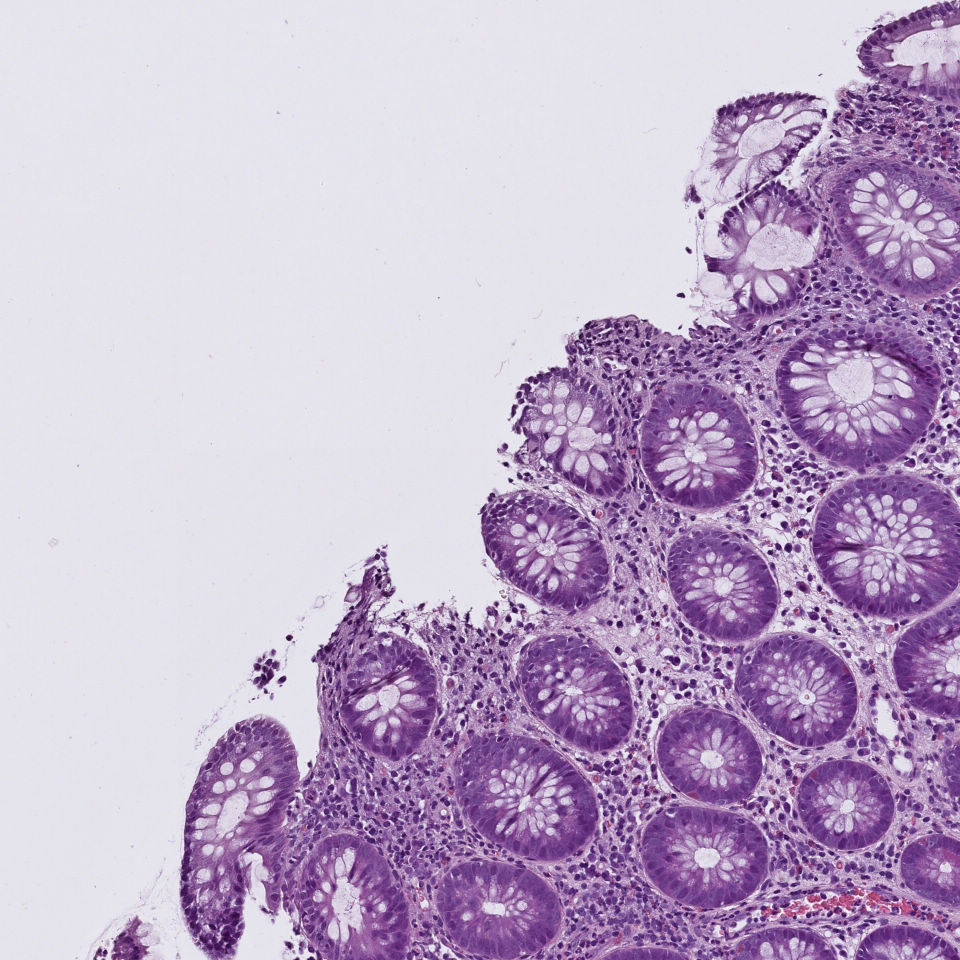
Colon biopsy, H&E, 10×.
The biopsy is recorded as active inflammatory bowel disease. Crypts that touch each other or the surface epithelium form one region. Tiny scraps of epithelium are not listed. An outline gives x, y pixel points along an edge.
Epithelium makes up about 50% of the tissue, in 26 regions, 13 cut by the border.
Epithelium:
(809, 93) (753, 95) (722, 107) (716, 116) (712, 132) (716, 144) (714, 166) (729, 172) (741, 160) (740, 141) (751, 127) (776, 120) (786, 124) (803, 114) (815, 117) (788, 128) (777, 144) (752, 157) (746, 173) (756, 172) (757, 181) (752, 191) (725, 213) (718, 229) (725, 254) (706, 257) (708, 270) (721, 276) (731, 291) (734, 308) (724, 311) (721, 317) (742, 331) (790, 311) (803, 297) (809, 280) (809, 263) (788, 269) (761, 269) (745, 261) (750, 242) (767, 226) (779, 226) (806, 239) (816, 229) (817, 217) (807, 190) (790, 188) (776, 180) (821, 131) (827, 114)
(959, 0) (939, 2) (880, 26) (859, 51) (862, 72) (884, 85) (959, 106) (959, 61) (932, 70) (927, 62) (915, 66) (896, 60) (896, 47) (908, 38) (958, 26)
(828, 181) (842, 241) (874, 281) (916, 300) (959, 281) (959, 191) (948, 180) (868, 157)
(539, 374) (526, 389) (517, 422) (529, 455) (587, 494) (612, 498) (628, 475) (612, 397) (577, 367)
(676, 382) (658, 391) (644, 419) (642, 464) (666, 498) (704, 513) (716, 511) (753, 484) (759, 469) (756, 438) (725, 391)
(901, 324) (825, 329) (797, 340) (779, 363) (776, 384) (789, 426) (834, 464) (888, 464) (909, 451) (935, 414) (942, 373) (934, 350); excluding (862, 360) (871, 367) (872, 391) (866, 400) (850, 404) (836, 395) (831, 385) (831, 374) (849, 362)
(490, 508) (482, 517) (483, 540) (511, 583) (540, 604) (569, 613) (600, 600) (611, 566) (593, 528) (574, 508) (533, 492)
(913, 475) (851, 479) (819, 507) (812, 538) (818, 571) (862, 614) (922, 614) (959, 583) (959, 509) (947, 492)
(387, 633) (380, 634) (347, 671) (341, 714) (367, 750) (394, 761) (412, 755) (427, 737) (439, 696) (436, 673) (424, 651)
(526, 647) (518, 674) (538, 719) (591, 752) (612, 751) (628, 739) (635, 720) (632, 693) (604, 650) (572, 635) (543, 636)
(683, 535) (669, 551) (667, 578) (687, 621) (705, 635) (732, 643) (759, 635) (774, 618) (780, 601) (763, 559) (735, 534) (716, 526)
(764, 641) (739, 667) (735, 680) (737, 693) (757, 721) (807, 748) (844, 736) (859, 705) (857, 684) (847, 664) (822, 642) (785, 632)
(959, 599) (912, 626) (898, 640) (892, 660) (904, 697) (935, 717) (959, 719) (959, 673) (947, 668) (951, 659) (959, 661)
(270, 717) (238, 723) (218, 741) (186, 805) (181, 909) (192, 936) (214, 958) (233, 954) (244, 927) (254, 866) (248, 855) (261, 857) (268, 905) (276, 907) (282, 897) (283, 822) (300, 771) (289, 733); excluding (245, 799) (247, 801) (243, 813) (238, 817) (238, 822) (230, 830) (221, 835) (220, 819) (226, 809) (226, 802) (234, 798)
(465, 743) (453, 766) (456, 796) (485, 837) (547, 863) (591, 839) (600, 820) (596, 797) (570, 761) (517, 733) (489, 731)
(679, 710) (662, 733) (657, 749) (660, 767) (673, 787) (713, 804) (748, 798) (763, 771) (763, 754) (749, 729) (717, 710)
(814, 769) (803, 780) (797, 797) (798, 813) (807, 830) (821, 843) (840, 851) (854, 851) (879, 841) (895, 813) (893, 796) (884, 778) (869, 765) (850, 760) (834, 760)
(959, 740) (947, 748) (940, 764) (947, 790) (959, 806)
(326, 839) (305, 864) (294, 893) (306, 935) (327, 959) (404, 959) (410, 907) (386, 861) (358, 837); excluding (340, 879) (345, 879) (347, 883) (351, 886) (350, 895) (352, 900) (347, 903) (345, 908) (345, 914) (347, 916) (350, 916) (353, 907) (355, 905) (358, 905) (359, 913) (361, 916) (358, 927) (355, 927) (350, 924) (347, 926) (348, 937) (346, 939) (344, 939) (342, 935) (341, 921) (339, 919) (339, 914) (333, 906) (333, 901) (336, 898) (339, 889) (338, 881)
(439, 883) (436, 906) (452, 939) (470, 953) (515, 959) (548, 946) (559, 934) (563, 914) (556, 894) (524, 868) (467, 862)
(646, 828) (645, 870) (660, 891) (685, 905) (716, 909) (736, 904) (767, 874) (767, 842) (758, 827) (738, 814) (680, 806) (661, 813)
(912, 843) (900, 866) (907, 886) (927, 901) (959, 908) (959, 841) (932, 834)
(139, 921) (132, 922) (117, 938) (112, 952) (113, 959) (145, 959) (148, 952) (143, 943) (145, 935) (140, 932)
(600, 959) (687, 959) (677, 953) (659, 948) (618, 949)
(733, 959) (836, 959) (822, 937) (791, 927) (760, 931) (740, 942)
(855, 959) (959, 959) (955, 947) (941, 936) (901, 925) (874, 931) (860, 944)